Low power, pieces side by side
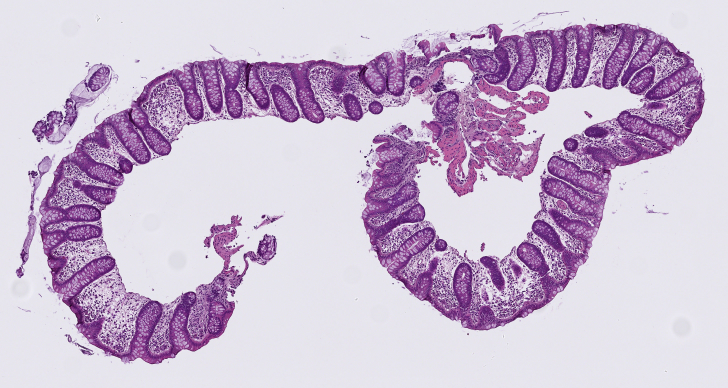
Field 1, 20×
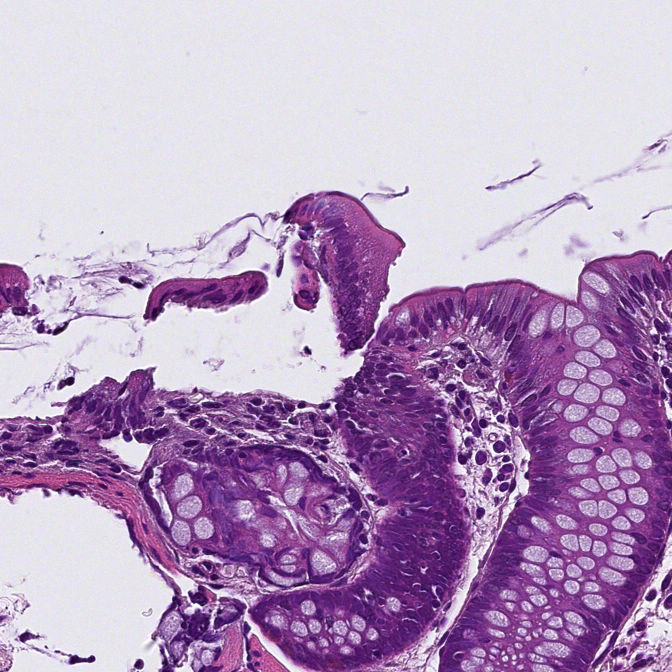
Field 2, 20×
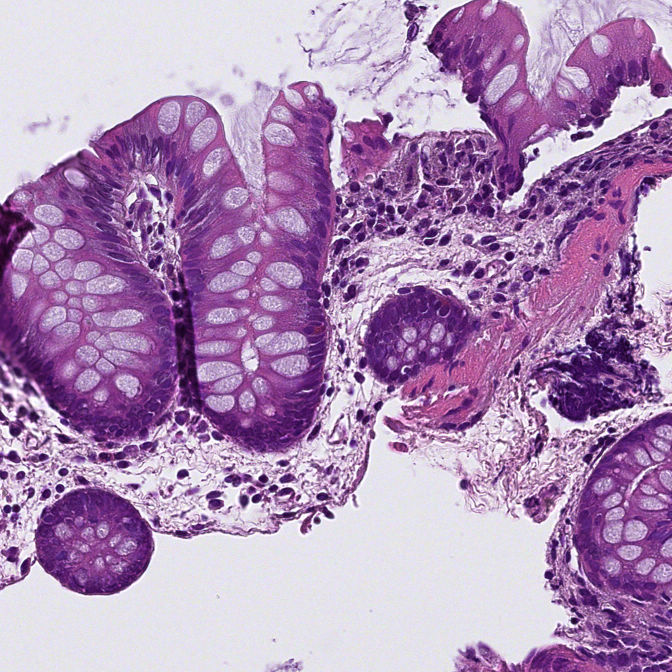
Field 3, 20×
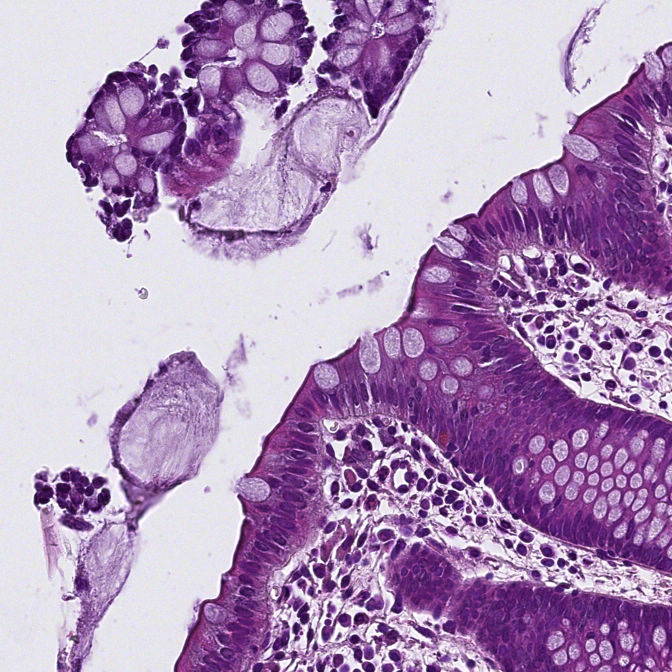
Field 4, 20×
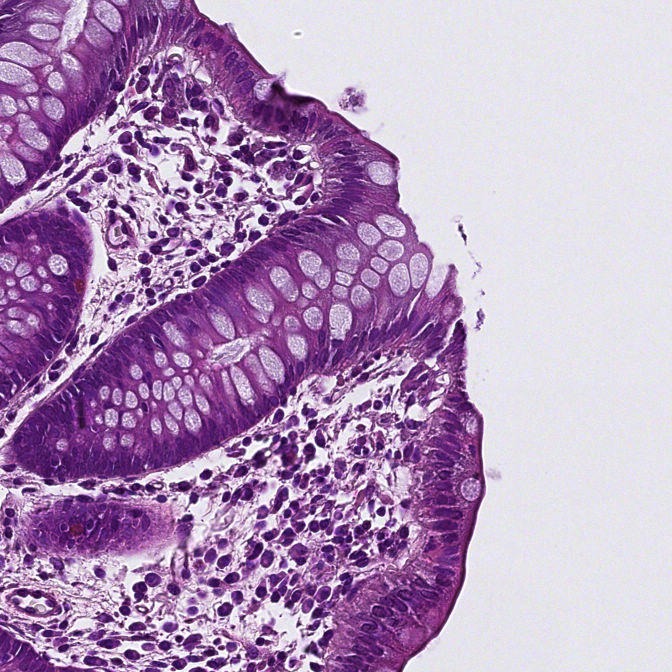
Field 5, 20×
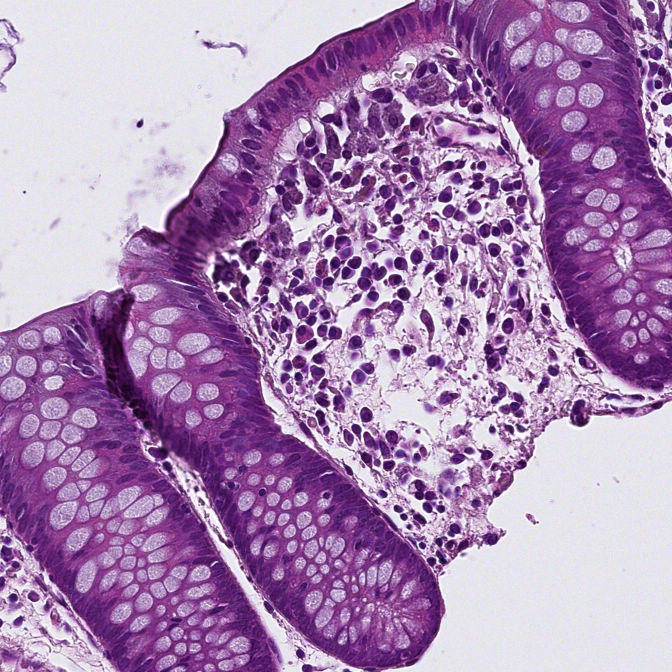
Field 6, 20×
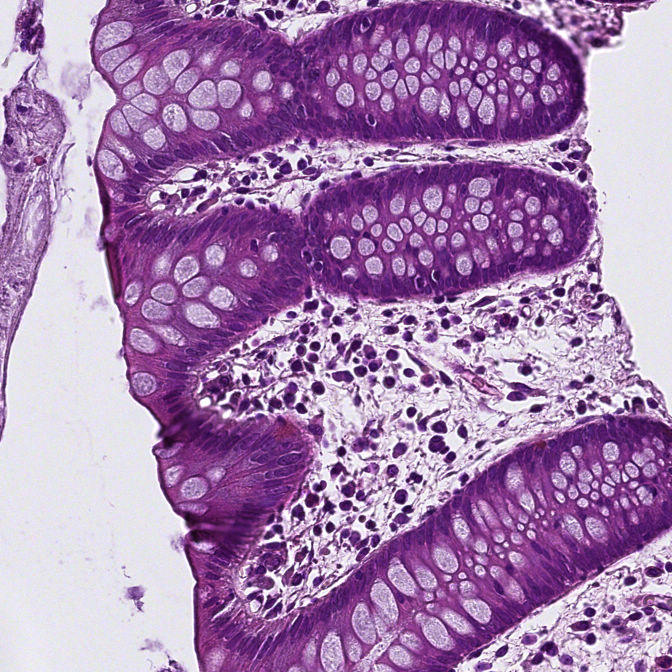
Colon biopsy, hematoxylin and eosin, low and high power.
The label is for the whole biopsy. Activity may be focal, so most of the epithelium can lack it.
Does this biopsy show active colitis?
Inactive: the epithelium is free of neutrophils.